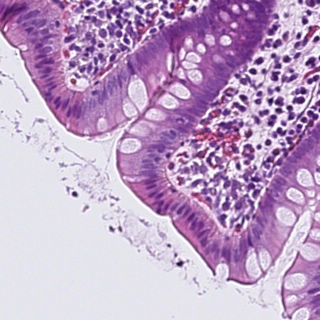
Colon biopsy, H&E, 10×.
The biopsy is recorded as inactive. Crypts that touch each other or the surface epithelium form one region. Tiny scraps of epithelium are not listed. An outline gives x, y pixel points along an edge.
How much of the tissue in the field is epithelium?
About 55%.
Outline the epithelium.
(0, 0) (0, 31) (18, 50) (53, 115) (79, 137) (97, 138) (122, 128) (116, 166) (124, 184) (156, 214) (168, 216) (212, 271) (222, 264) (229, 280) (256, 284) (273, 270) (308, 210) (303, 244) (315, 256) (296, 254) (281, 280) (280, 295) (290, 315) (305, 308) (307, 319) (319, 319) (319, 123) (282, 165) (241, 233) (223, 231) (168, 177) (174, 152) (231, 77) (254, 56) (278, 0) (211, 0) (199, 14) (165, 28) (102, 80) (81, 90) (68, 83) (61, 16) (52, 4); excluding (135, 80) (141, 80) (143, 82) (147, 95) (147, 104) (141, 111) (129, 96) (129, 85)